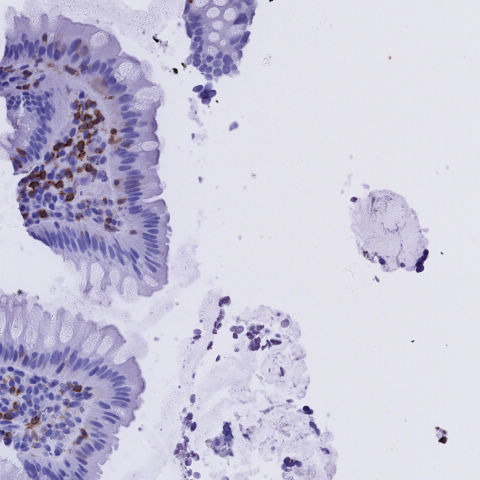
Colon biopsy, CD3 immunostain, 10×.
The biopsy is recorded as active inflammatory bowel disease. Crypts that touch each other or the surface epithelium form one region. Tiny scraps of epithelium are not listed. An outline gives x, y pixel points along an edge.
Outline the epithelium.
(23, 13) (4, 35) (0, 67) (32, 65) (54, 74) (38, 86) (2, 93) (11, 131) (0, 138) (0, 150) (14, 175) (31, 169) (58, 133) (69, 81) (81, 81) (109, 119) (109, 170) (125, 222) (118, 233) (60, 222) (27, 233) (82, 275) (82, 296) (98, 307) (110, 305) (114, 294) (150, 298) (170, 277) (171, 214) (162, 196) (157, 119) (165, 94) (150, 65) (127, 52) (113, 32) (64, 15)
(185, 0) (182, 17) (190, 65) (208, 82) (232, 76) (250, 42) (258, 0)
(0, 292) (0, 365) (77, 380) (93, 394) (63, 458) (20, 457) (14, 463) (0, 457) (0, 479) (100, 479) (118, 434) (136, 420) (147, 381) (137, 356) (125, 350) (128, 340) (112, 323) (64, 307) (52, 312) (23, 295)
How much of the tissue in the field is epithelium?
About 50%.